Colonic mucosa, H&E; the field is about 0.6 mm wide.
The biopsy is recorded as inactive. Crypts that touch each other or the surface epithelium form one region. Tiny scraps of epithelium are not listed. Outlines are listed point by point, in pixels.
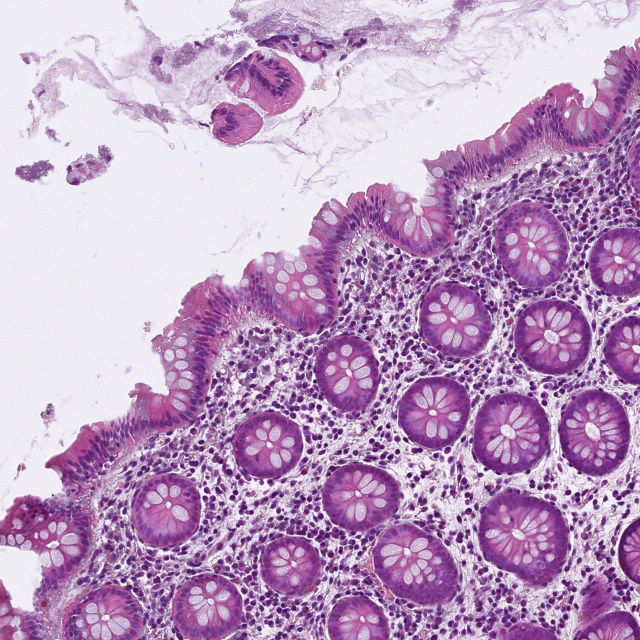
Epithelium makes up about 45% of the tissue, in 23 regions, 9 cut by the border.
Epithelium:
639,38 606,62 589,105 571,85 556,84 493,135 428,160 430,192 418,213 414,197 390,184 375,184 353,193 345,204 335,199 326,203 314,218 309,242 290,263 281,252 266,252 261,262 244,268 237,285 215,276 195,286 180,315 154,339 168,392 135,383 124,415 86,426 50,462 64,494 19,498 0,524 0,545 48,556 31,611 14,607 0,581 0,639 55,639 51,610 92,549 97,478 110,462 130,455 152,434 195,420 221,349 241,322 255,315 302,333 322,328 338,310 343,257 362,237 388,240 423,257 434,255 453,237 458,195 464,188 495,180 532,155 587,151 603,144 639,99
341,49 297,30 258,38 258,49 225,74 228,89 239,101 223,102 213,111 215,137 227,145 242,146 261,130 266,117 282,114 296,104 305,84 297,68 280,52 317,63
522,203 503,214 495,230 495,245 512,277 537,289 560,277 570,248 563,228 549,211
617,228 599,238 589,257 589,270 602,291 629,297 639,293 639,231
343,335 328,342 318,353 316,381 332,405 344,412 359,412 377,394 381,381 378,361 368,343
448,377 419,380 398,404 398,422 409,439 434,450 453,444 461,436 471,412 465,389
445,282 422,299 420,330 428,343 443,354 473,356 487,345 494,329 488,308 470,288
531,304 516,322 515,344 521,359 531,369 554,376 570,374 582,366 593,342 582,311 556,299
626,317 606,337 604,354 609,367 621,379 639,386 639,317
177,474 151,477 133,501 132,521 141,539 151,546 179,544 198,528 202,512 200,494 193,483
261,412 250,417 238,429 234,441 235,458 252,475 261,479 276,479 297,465 304,442 295,423 276,412
352,463 340,467 328,479 322,499 334,523 360,532 383,523 398,510 401,490 384,470
515,392 489,399 478,413 473,431 473,451 479,461 509,475 536,466 551,445 551,425 543,408 533,398
504,492 482,512 478,530 482,553 530,586 547,587 561,573 571,546 567,522 550,502 517,490
589,390 575,397 563,412 558,434 570,465 600,477 618,468 627,456 631,426 614,396
142,608 121,587 85,591 65,609 61,639 135,639 144,623
204,574 179,589 173,603 173,617 180,630 192,639 219,639 238,626 244,614 243,601 232,583 214,574
285,537 267,548 261,558 261,575 272,588 300,597 317,584 321,561 316,549 306,539
330,614 328,631 331,639 390,639 388,620 382,609 364,596 342,600
391,527 372,552 376,572 387,588 424,606 450,600 458,589 459,572 441,541 410,523
507,639 560,639 546,629 530,625 518,626 510,633
582,591 582,628 574,639 639,639 639,625 634,617 624,611 606,612 610,601 602,584 595,581
639,517 625,530 618,546 618,561 628,578 638,584